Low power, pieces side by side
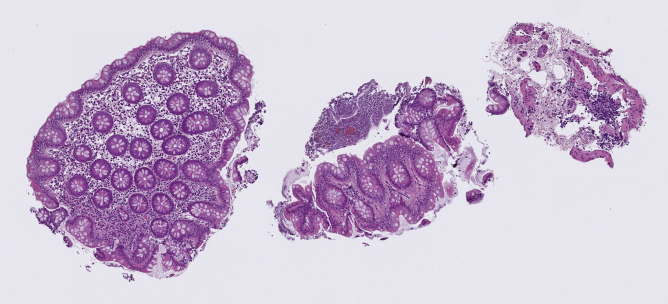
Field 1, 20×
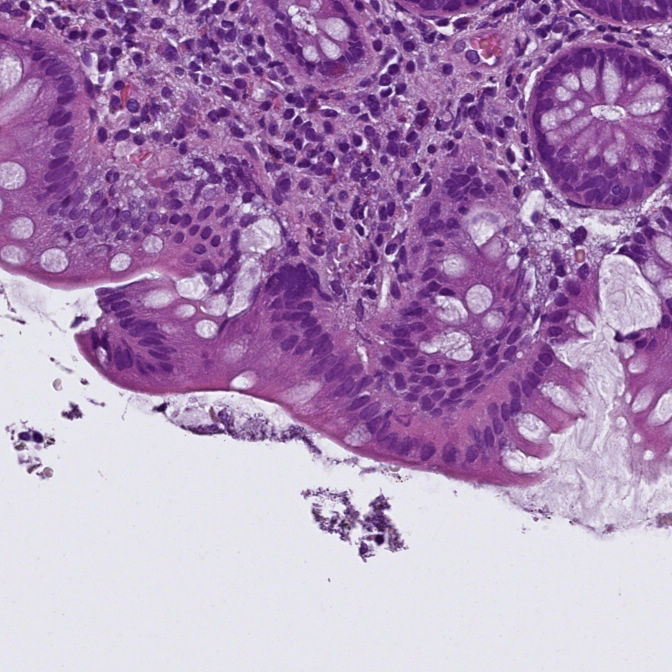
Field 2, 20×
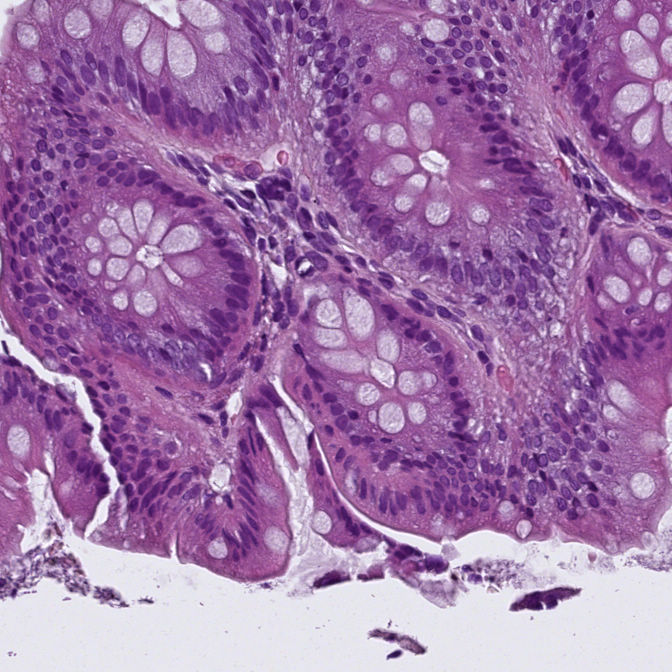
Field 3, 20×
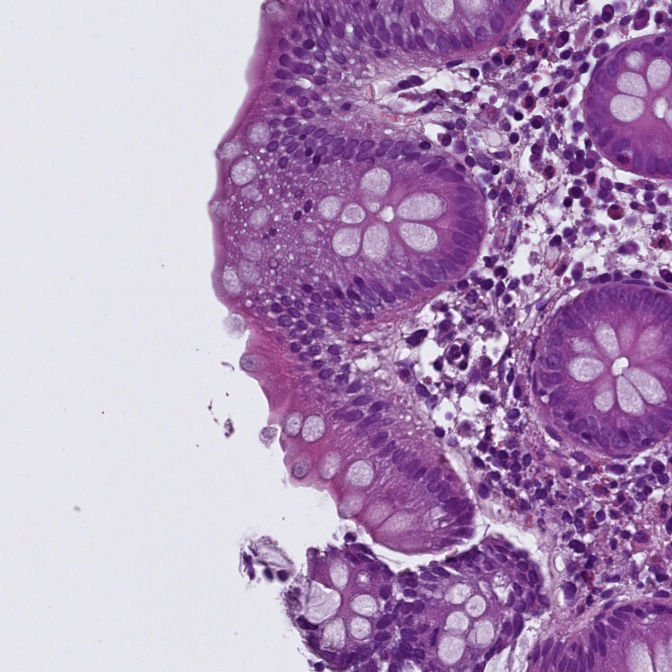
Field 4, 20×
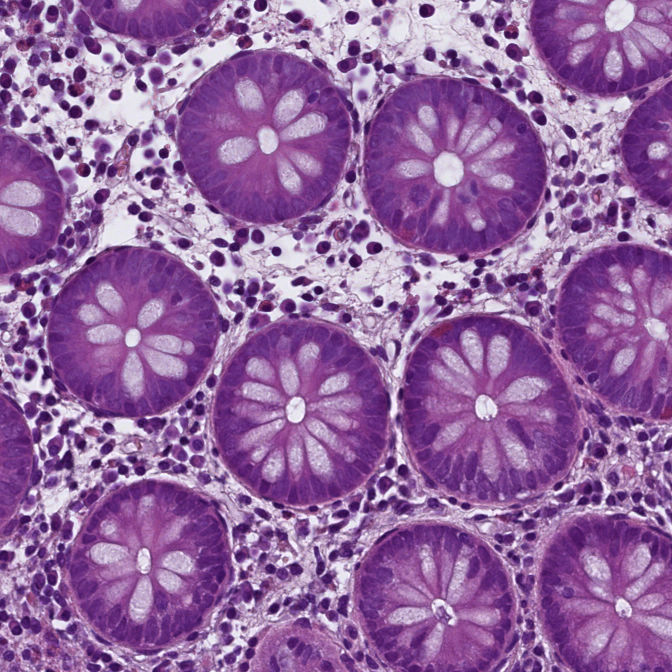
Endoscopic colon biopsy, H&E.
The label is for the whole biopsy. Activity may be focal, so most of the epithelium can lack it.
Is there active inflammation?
Inactive: the epithelium is free of neutrophils.